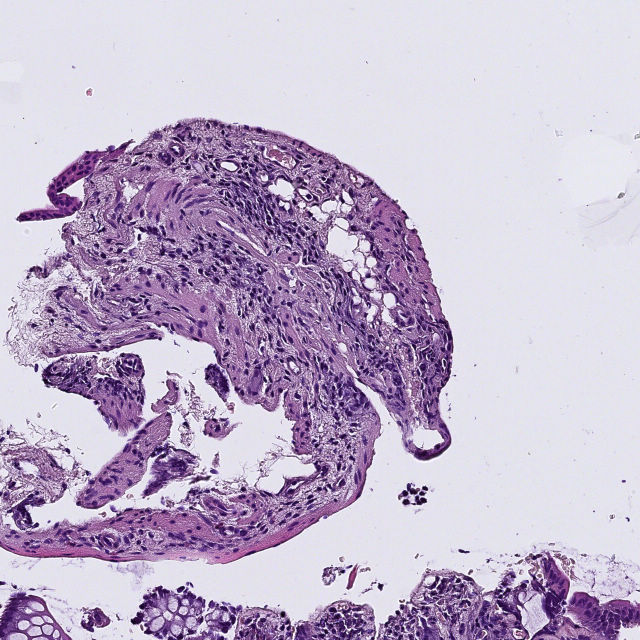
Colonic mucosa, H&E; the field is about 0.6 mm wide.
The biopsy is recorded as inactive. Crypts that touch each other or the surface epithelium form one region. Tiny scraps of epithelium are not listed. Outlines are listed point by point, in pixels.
Epithelium:
127,144 124,143 118,148 111,146 104,151 87,151 48,186 46,195 51,204 48,207 28,210 20,214 18,219 22,222 47,221 69,217 80,211 83,206 82,202 64,191 79,180 93,174 99,163 123,156 128,147
0,621 0,639 72,639 46,602 36,595 22,592 14,596
99,608 88,610 86,613 87,619 81,622 82,627 89,632 93,632 96,628 103,628 110,623 110,619
134,619 159,639 228,639 236,610 187,591 159,588 146,598
424,614 419,619 419,639 439,639 439,633 434,618 429,613
541,562 547,615 553,616 559,606 566,606 586,629 600,639 617,639 621,628 639,628 638,602 623,599 603,602 587,592 572,592 569,579 553,560
Epithelium makes up about 5% of the tissue, in 6 regions, 4 cut by the border.